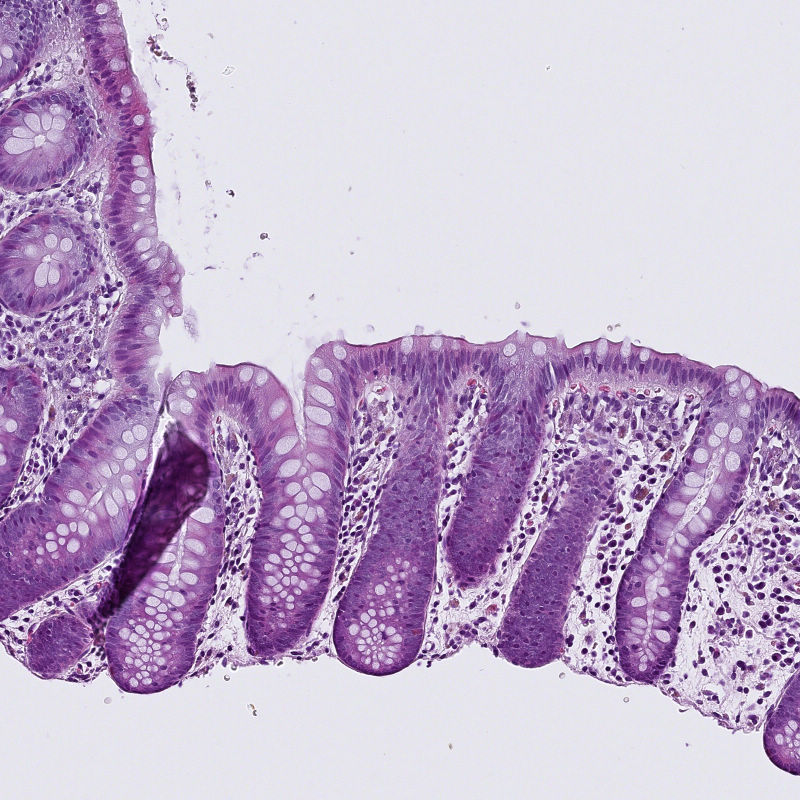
Colon biopsy, H&E, 10×.
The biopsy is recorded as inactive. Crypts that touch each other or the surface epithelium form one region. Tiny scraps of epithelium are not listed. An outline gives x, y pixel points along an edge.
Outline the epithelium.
0,0 0,92 36,59 73,46 86,53 89,81 106,115 98,131 79,84 15,104 0,119 0,186 29,193 101,158 108,173 101,211 127,289 105,355 115,371 114,393 40,498 0,523 0,622 92,570 128,538 131,543 109,588 39,627 26,650 30,668 45,677 62,674 82,656 92,624 109,615 104,652 122,690 155,694 191,669 225,547 212,449 220,417 244,430 262,495 251,539 245,635 265,657 299,643 333,578 352,410 370,385 386,380 406,394 403,452 383,486 377,530 339,602 332,636 339,659 374,677 400,672 415,661 426,632 437,567 440,443 454,392 467,380 488,390 488,417 444,544 455,581 468,590 496,565 523,509 548,405 579,380 694,393 702,404 691,443 650,513 616,594 621,668 641,683 656,681 680,639 694,552 738,508 764,428 778,421 799,451 799,397 735,365 710,366 607,338 568,347 515,334 487,344 444,335 372,345 331,341 306,365 302,428 289,391 262,366 156,374 158,312 169,315 179,305 183,270 159,239 154,128 116,2
67,213 29,217 1,243 0,296 12,311 33,315 53,308 95,276 98,247
21,367 0,370 0,511 16,485 45,408 41,382
599,454 576,465 561,508 532,549 510,596 499,648 516,666 539,668 560,656 588,534 614,485 612,463
799,673 788,685 763,733 764,750 770,760 799,776
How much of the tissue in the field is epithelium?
About 65%.